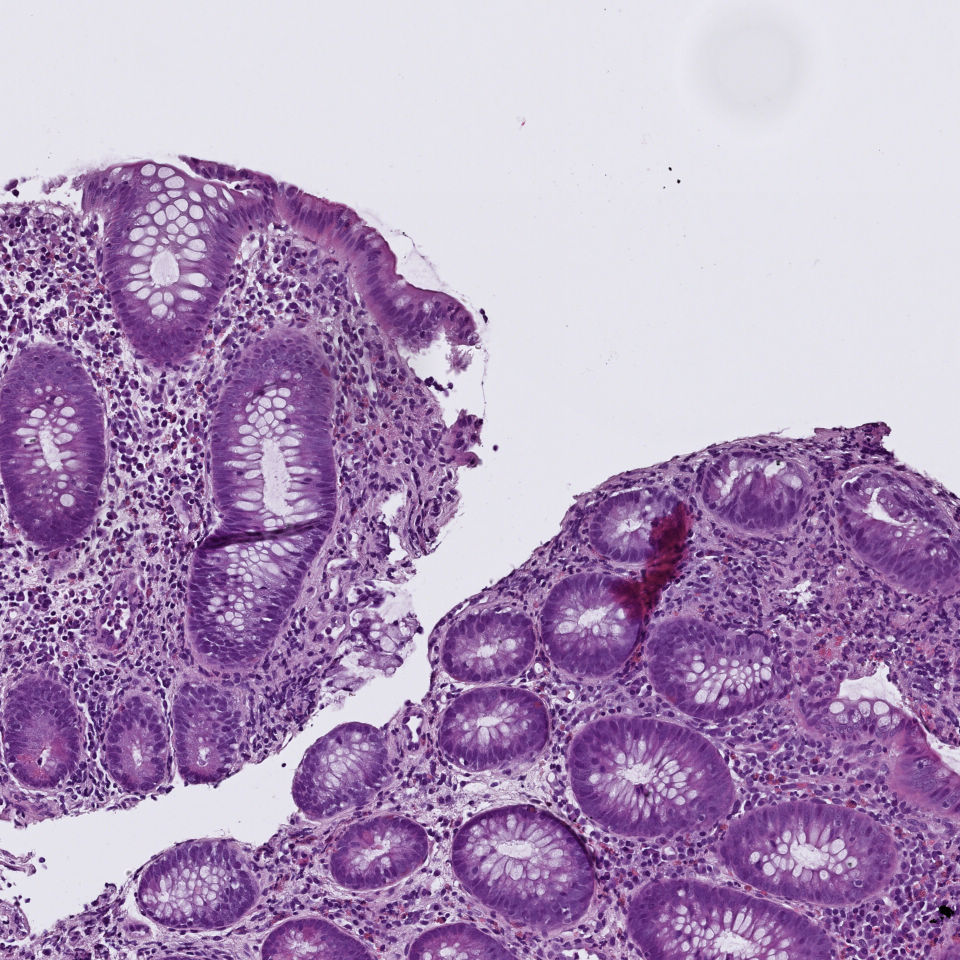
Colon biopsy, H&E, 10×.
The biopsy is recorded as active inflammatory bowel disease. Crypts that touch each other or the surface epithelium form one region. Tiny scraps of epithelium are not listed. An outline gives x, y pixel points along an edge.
Epithelium makes up about 45% of the tissue, in 24 regions, 6 cut by the border.
Epithelium:
73,183 82,208 103,219 103,274 126,337 156,366 196,352 244,239 283,223 344,261 393,346 414,353 442,334 455,347 479,341 470,312 442,291 409,283 385,239 344,204 193,157 184,160 193,175 143,160; excluding 169,253 177,264 178,277 174,279 172,276 168,275 164,278 164,282 162,284 157,284 151,274 151,267 155,258 159,254
39,345 16,357 1,385 0,471 26,539 57,550 82,538 98,513 108,465 105,412 78,362
299,330 278,329 245,351 214,410 221,522 196,551 187,605 190,640 214,670 249,666 269,650 336,519 333,378 319,346; excluding 266,442 274,442 283,456 288,476 287,495 284,502 290,509 286,514 272,510 266,503 267,482 263,473
462,409 456,421 448,429 450,454 458,466 472,469 479,464 480,459 470,451 470,448 480,441 484,421
686,510 662,488 622,492 598,508 588,532 597,553 621,564 655,562 667,557 673,538 686,531
773,446 730,450 700,476 701,499 715,518 753,533 780,531 796,520 811,482 797,462
839,492 834,506 842,537 890,582 922,595 959,586 959,536 942,510 926,508 907,493 909,480 871,469
378,590 356,588 356,599 344,603 343,615 350,632 336,640 322,673 319,695 326,707 339,710 348,696 354,696 377,675 394,674 405,661 401,651 414,644 416,634 425,631 412,610 387,621 379,612 385,598
530,620 521,613 494,610 469,614 448,631 442,666 463,683 514,677 535,653 537,638
583,573 551,591 540,617 541,635 556,666 575,677 597,679 619,668 644,638 646,601 631,582
648,646 650,678 684,713 716,722 792,694 808,730 845,744 887,745 895,752 895,786 927,811 959,822 959,774 903,709 882,697 840,694 849,662 836,662 803,687 792,655 762,635 725,634 693,616 669,619
33,677 7,696 4,754 19,782 46,791 58,786 76,769 82,753 83,725 65,687 50,679
137,695 129,698 111,721 106,760 111,776 127,791 146,793 165,777 167,744 158,707 149,698
186,682 176,691 172,707 176,763 191,784 211,785 221,781 234,762 244,715 225,691
375,727 348,722 306,751 292,783 292,796 302,813 328,819 364,806 388,785 388,743
535,695 516,687 492,687 459,697 445,712 438,731 449,760 474,773 533,763 551,732 547,710
572,745 568,770 580,807 623,836 710,826 736,794 715,747 684,726 612,716 587,726
244,855 221,838 197,839 174,847 142,876 135,894 137,906 143,915 167,928 212,931 236,923 259,895
426,833 416,823 393,814 356,823 338,839 330,857 331,873 339,884 356,891 392,885 427,858 430,845
458,831 451,866 485,906 543,932 568,928 586,913 595,860 581,836 551,812 510,805 480,813
626,914 647,959 837,959 829,936 803,915 696,880 649,884
719,850 721,863 760,891 829,906 851,905 879,891 898,858 885,828 854,810 813,801 784,802 746,815 731,826
261,950 261,959 376,959 361,942 317,917 281,924
408,959 519,959 499,941 464,922 428,930 414,942